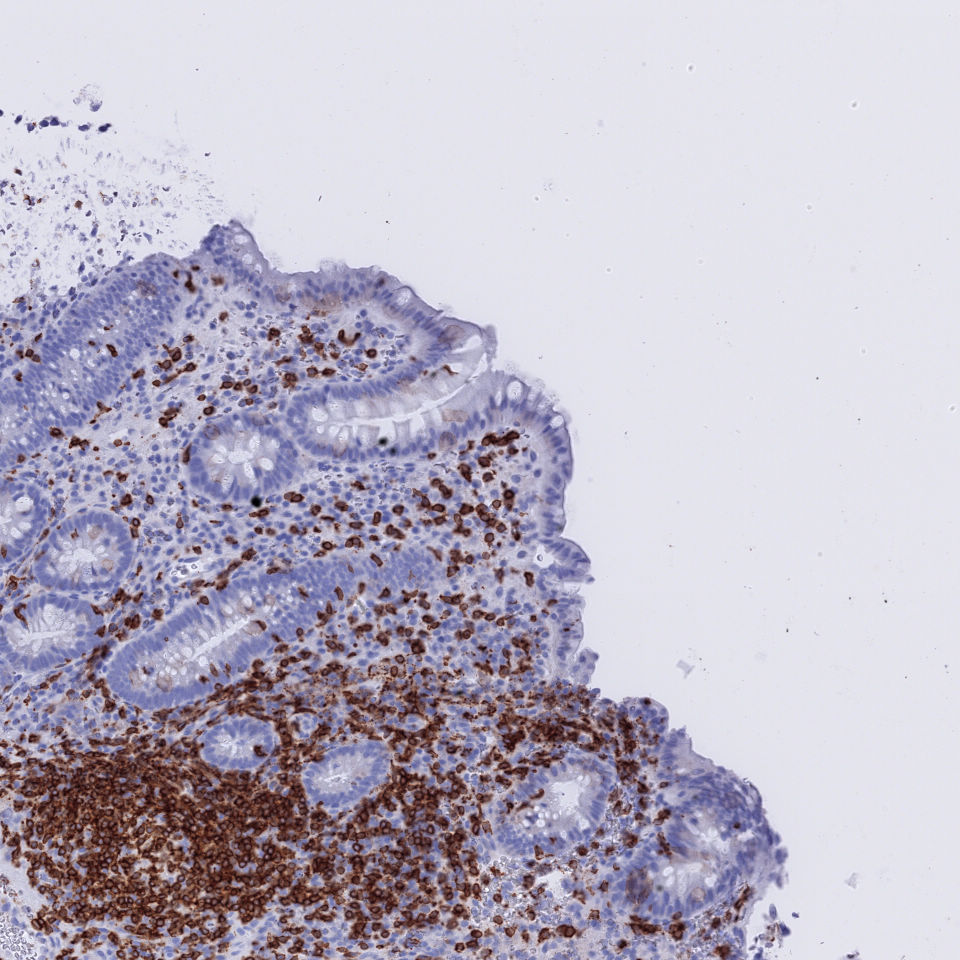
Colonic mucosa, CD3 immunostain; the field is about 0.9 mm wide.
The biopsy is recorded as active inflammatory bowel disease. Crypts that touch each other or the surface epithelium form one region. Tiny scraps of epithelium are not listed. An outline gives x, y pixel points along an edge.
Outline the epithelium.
(0, 383) (0, 471) (25, 463) (101, 414) (128, 375) (180, 323) (202, 278) (239, 293) (258, 313) (373, 308) (415, 344) (401, 366) (295, 396) (283, 416) (287, 434) (269, 415) (247, 410) (209, 422) (183, 454) (190, 485) (217, 502) (256, 503) (304, 477) (303, 452) (366, 465) (452, 451) (504, 426) (524, 429) (544, 459) (537, 541) (552, 557) (533, 586) (549, 613) (558, 671) (577, 684) (591, 682) (600, 655) (582, 644) (586, 600) (577, 587) (589, 579) (592, 562) (562, 535) (575, 464) (571, 417) (541, 389) (494, 367) (498, 338) (492, 327) (430, 305) (396, 276) (334, 261) (316, 271) (281, 271) (234, 218) (213, 226) (187, 257) (152, 253) (107, 278) (69, 308) (21, 370); excluding (437, 403) (435, 407) (427, 409) (421, 413) (424, 424) (422, 427) (415, 431) (412, 430) (412, 422) (410, 419) (408, 419) (405, 421) (394, 422) (392, 424) (394, 434) (392, 436) (389, 434) (381, 436) (381, 428) (374, 422) (376, 419) (393, 417) (398, 413) (407, 414) (416, 411) (421, 408) (426, 401) (433, 401)
(13, 478) (0, 479) (0, 565) (19, 558) (46, 521) (46, 501) (40, 491)
(123, 522) (110, 513) (97, 511) (75, 514) (53, 529) (35, 556) (37, 581) (44, 587) (60, 591) (101, 591) (111, 587) (138, 557) (135, 543)
(104, 614) (88, 601) (58, 594) (16, 604) (0, 623) (0, 696) (17, 673) (39, 675) (86, 656) (105, 634)
(442, 555) (390, 545) (226, 582) (127, 645) (107, 680) (123, 700) (144, 709) (206, 696) (326, 621) (345, 601) (436, 585) (445, 572)
(271, 727) (252, 718) (219, 722) (203, 736) (201, 741) (203, 758) (211, 768) (218, 771) (246, 773) (257, 769) (278, 752) (276, 737)
(388, 747) (378, 739) (368, 739) (316, 755) (303, 775) (305, 793) (319, 808) (341, 809) (356, 804) (388, 775) (391, 763)
(611, 770) (590, 756) (570, 755) (534, 771) (495, 804) (496, 849) (511, 858) (554, 858) (591, 839) (613, 797)
(684, 726) (666, 735) (655, 777) (663, 788) (686, 795) (664, 829) (615, 873) (608, 888) (610, 902) (627, 913) (672, 921) (693, 917) (741, 888) (764, 883) (789, 858) (761, 794) (697, 752)
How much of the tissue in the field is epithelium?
About 35%.